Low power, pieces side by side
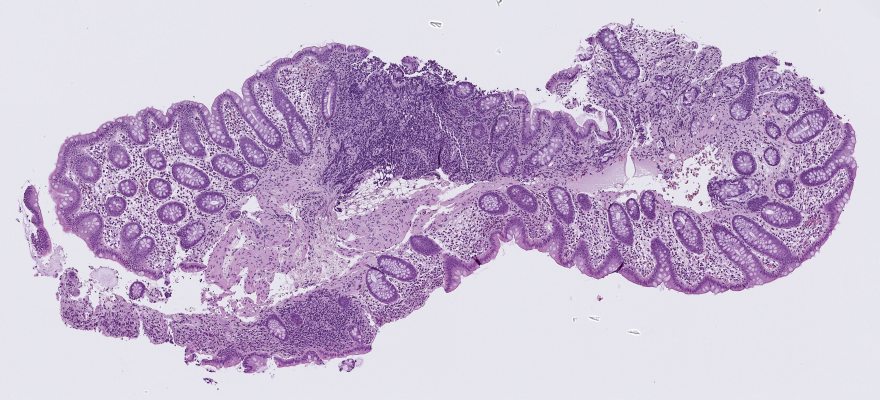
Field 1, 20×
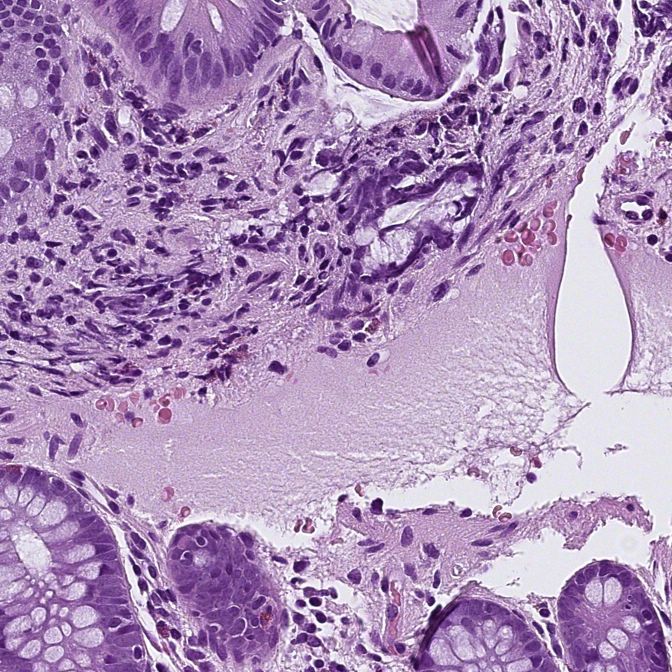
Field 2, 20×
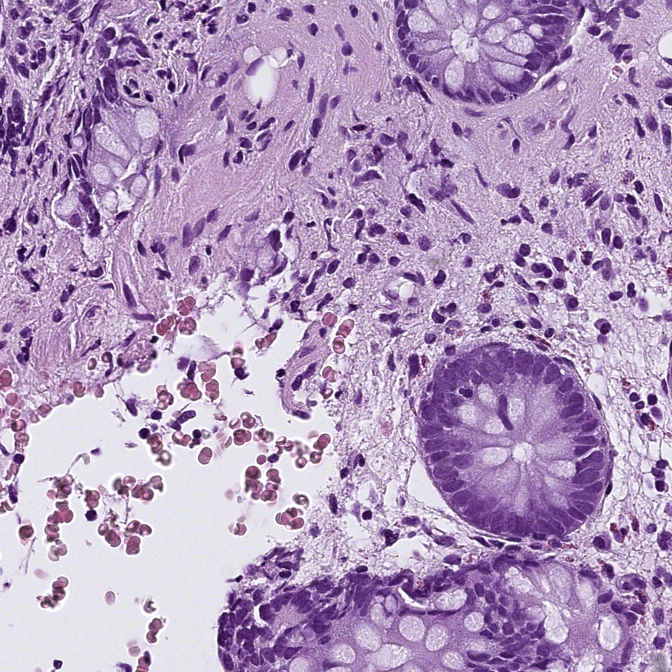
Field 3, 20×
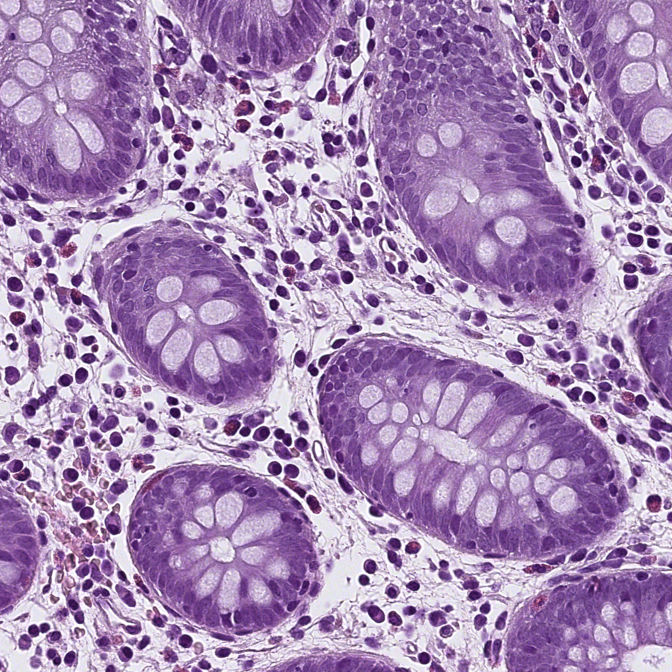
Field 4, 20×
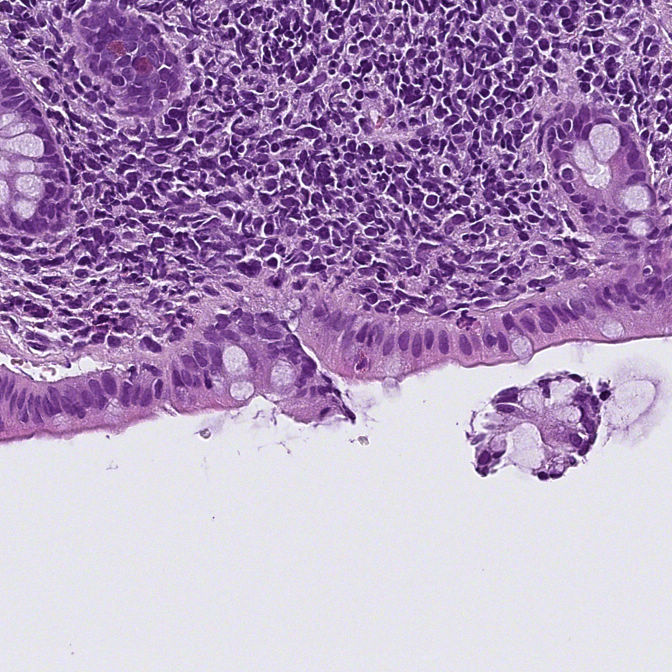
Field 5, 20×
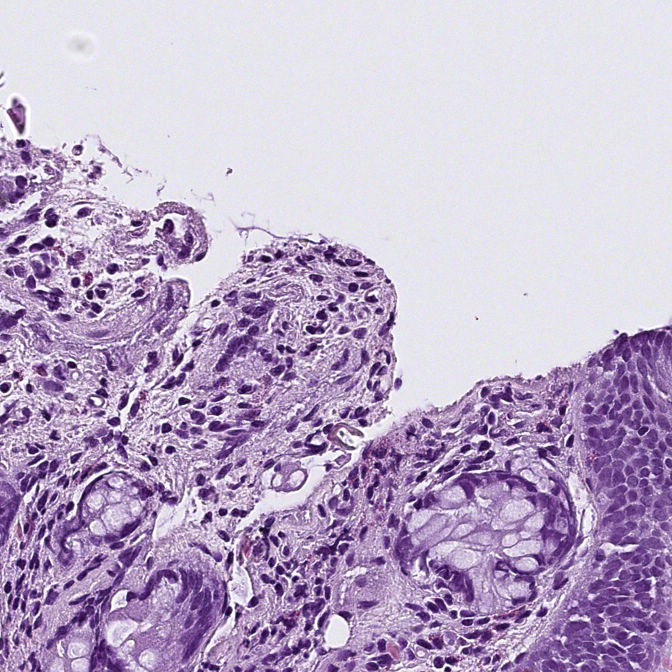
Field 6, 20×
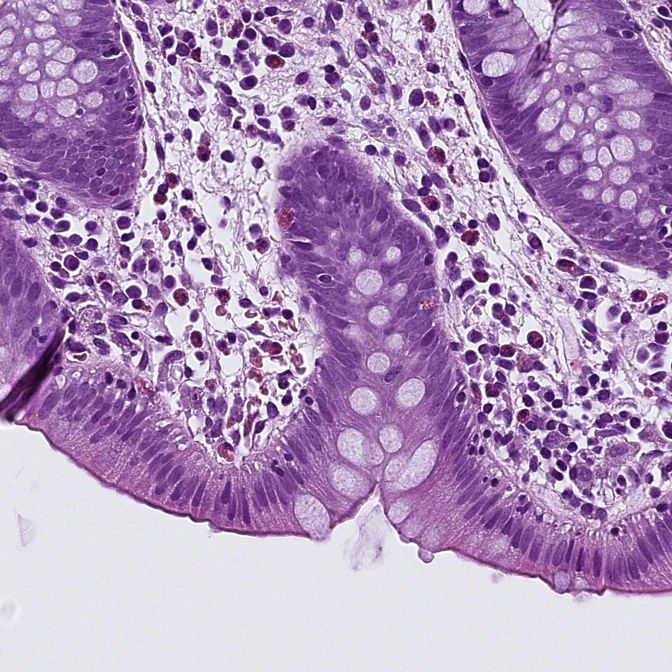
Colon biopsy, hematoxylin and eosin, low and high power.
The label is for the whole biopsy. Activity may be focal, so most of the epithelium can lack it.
No active colitis: no neutrophils within the epithelium.